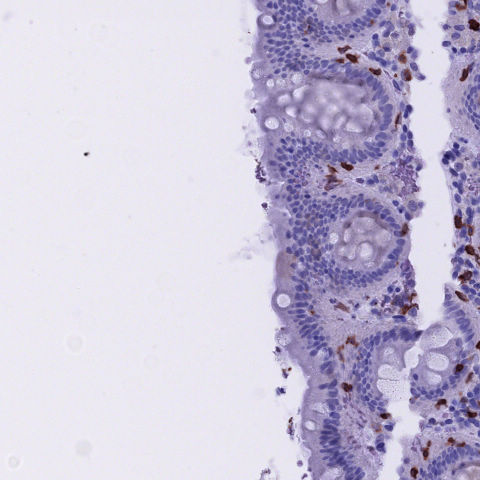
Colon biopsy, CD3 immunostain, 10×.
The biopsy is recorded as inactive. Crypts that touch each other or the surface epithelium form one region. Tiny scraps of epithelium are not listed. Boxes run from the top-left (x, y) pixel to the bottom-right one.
Epithelium:
(250, 0) to (479, 479)
(447, 60) to (479, 149)
(398, 437) to (479, 479)
Epithelium makes up about 65% of the tissue, in 3 regions, 3 cut by the border.